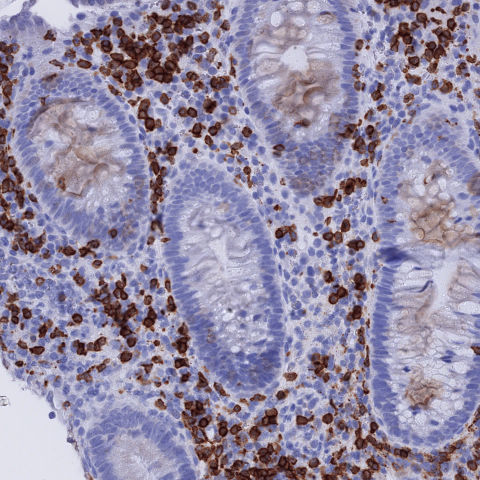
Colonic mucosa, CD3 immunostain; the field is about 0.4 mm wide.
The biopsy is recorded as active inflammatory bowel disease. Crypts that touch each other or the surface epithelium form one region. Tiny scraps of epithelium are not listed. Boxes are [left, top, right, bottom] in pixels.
Epithelium:
[0, 11, 51, 39]
[14, 65, 148, 252]
[233, 0, 363, 198]
[371, 113, 479, 447]
[162, 162, 286, 392]
[87, 405, 198, 479]
Epithelium makes up about 45% of the tissue, in 6 regions, 4 cut by the border.